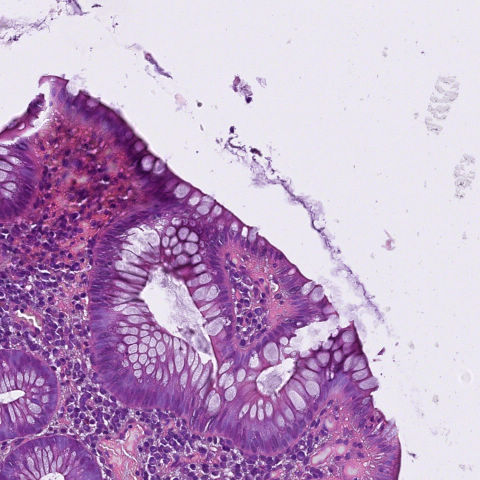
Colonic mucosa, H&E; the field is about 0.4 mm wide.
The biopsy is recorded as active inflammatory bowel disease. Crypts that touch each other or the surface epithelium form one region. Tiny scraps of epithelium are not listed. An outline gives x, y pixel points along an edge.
Epithelium:
48,76 61,128 26,135 43,108 34,101 0,132 0,222 28,210 38,154 54,141 95,150 127,176 133,196 98,238 87,284 90,357 105,387 249,453 285,450 332,403 370,455 360,479 399,479 398,432 375,406 378,381 355,326 305,352 291,343 336,313 323,288 178,176 116,111; excluding 155,271 171,275 187,288 204,324 212,327 204,346 196,348 187,340 172,334 154,319 147,303 140,295 152,280; excluding 233,254 241,254 264,268 281,293 274,325 250,346 241,345 237,339 235,306 226,274 226,259
18,349 0,350 0,394 23,392 0,401 0,442 41,431 60,403 59,382 49,366
103,478 91,452 77,439 62,434 38,437 14,449 0,471 0,479 41,479 48,474 60,474 64,479
Epithelium makes up about 55% of the tissue, in 3 regions, 3 cut by the border.